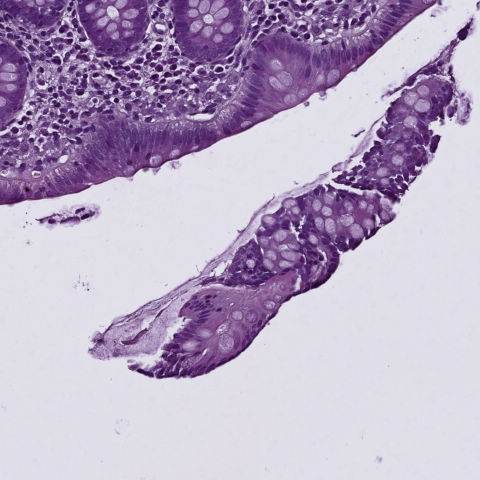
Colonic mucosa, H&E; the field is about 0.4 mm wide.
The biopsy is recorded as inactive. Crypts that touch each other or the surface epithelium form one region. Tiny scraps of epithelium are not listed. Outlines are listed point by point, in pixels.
Epithelium:
4,41 0,41 0,126 22,107 29,75 24,56
439,0 386,0 363,30 330,43 304,44 284,35 262,39 235,97 212,118 143,125 101,116 85,142 37,181 0,179 0,206 77,194 245,132 338,85
0,9 18,24 43,29 61,18 67,0 0,0
77,0 86,32 101,51 123,58 142,40 150,18 147,0
459,37 402,82 363,165 334,180 354,191 319,186 265,213 253,238 221,275 198,277 198,289 180,312 183,327 162,359 138,373 157,380 193,378 238,357 283,305 336,271 352,239 369,239 391,221 392,206 437,151 441,140 431,124 454,117 470,101 452,63
172,0 175,38 189,58 214,61 227,55 238,43 245,27 240,0
Epithelium makes up about 55% of the tissue, in 6 regions, 5 cut by the border.